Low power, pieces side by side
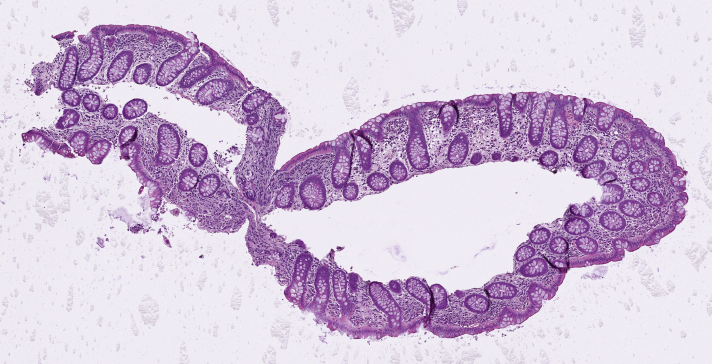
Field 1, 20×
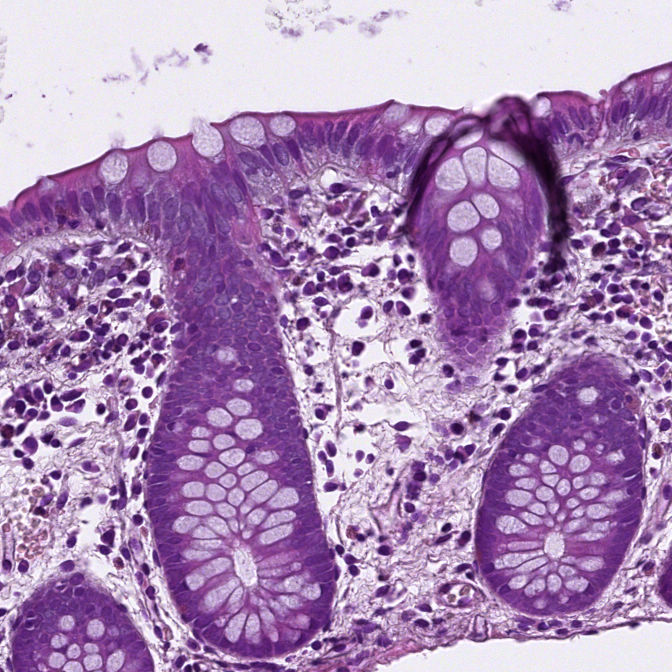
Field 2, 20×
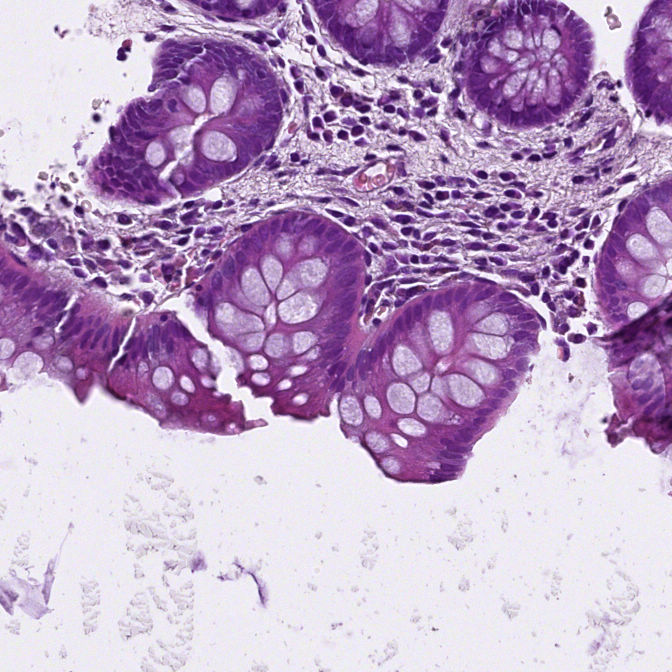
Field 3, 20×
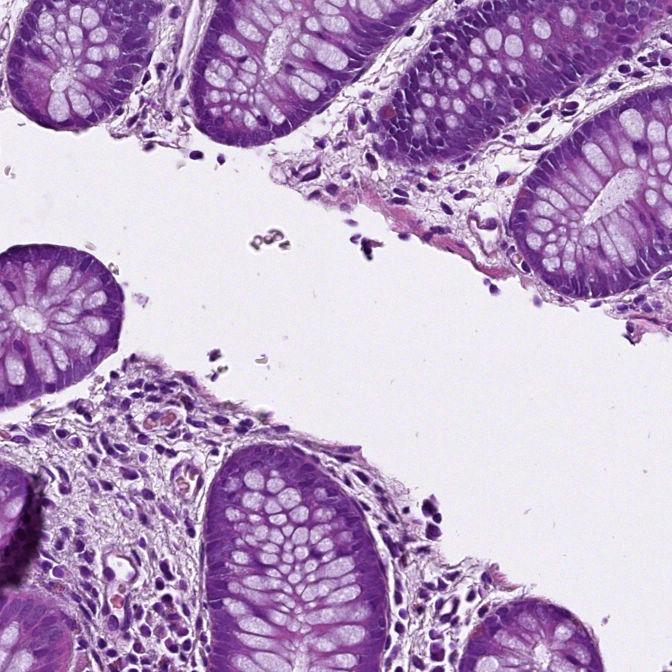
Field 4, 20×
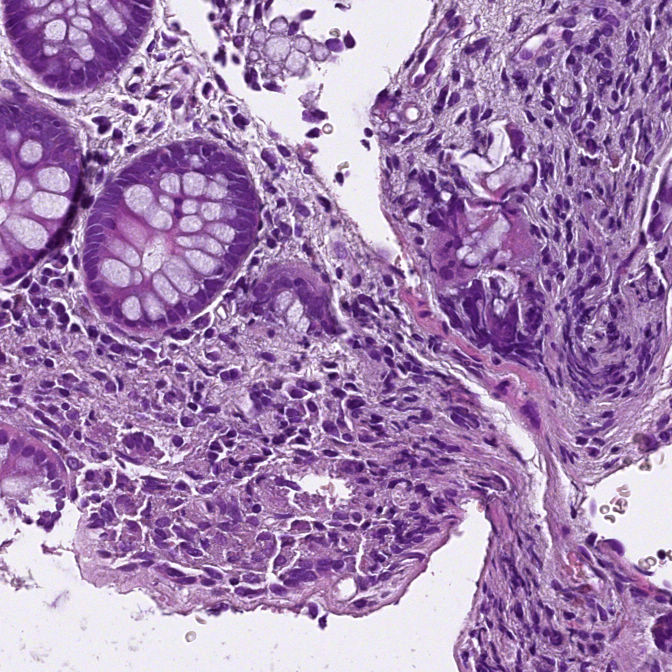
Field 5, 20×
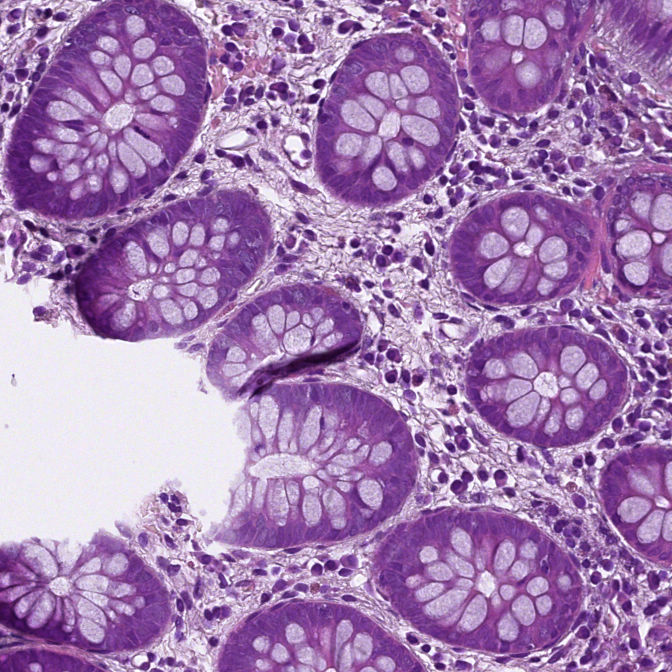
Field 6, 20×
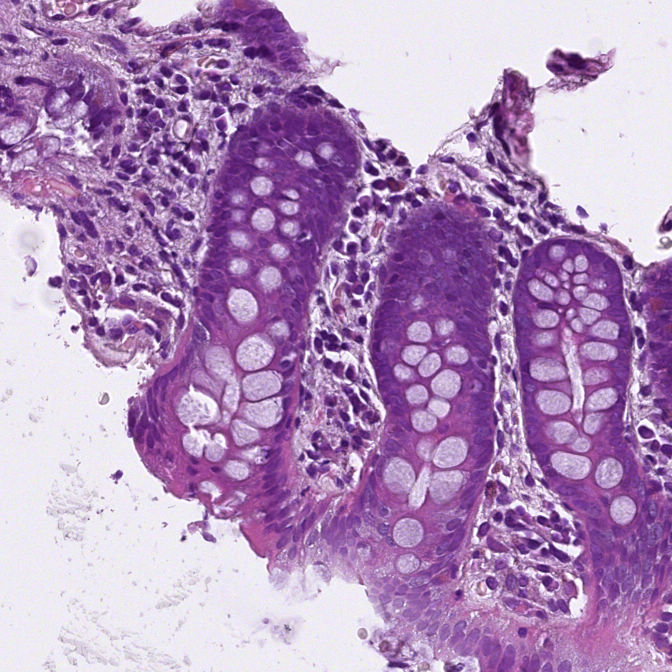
Endoscopic colon biopsy, H&E.
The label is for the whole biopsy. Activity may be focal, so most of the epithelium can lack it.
Colonic mucosa without active inflammation.